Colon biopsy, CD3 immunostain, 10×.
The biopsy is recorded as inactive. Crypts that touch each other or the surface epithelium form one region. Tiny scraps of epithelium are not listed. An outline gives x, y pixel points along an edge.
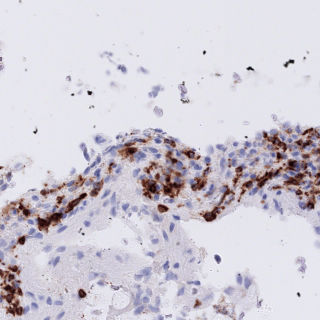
There is no epithelium in this field.